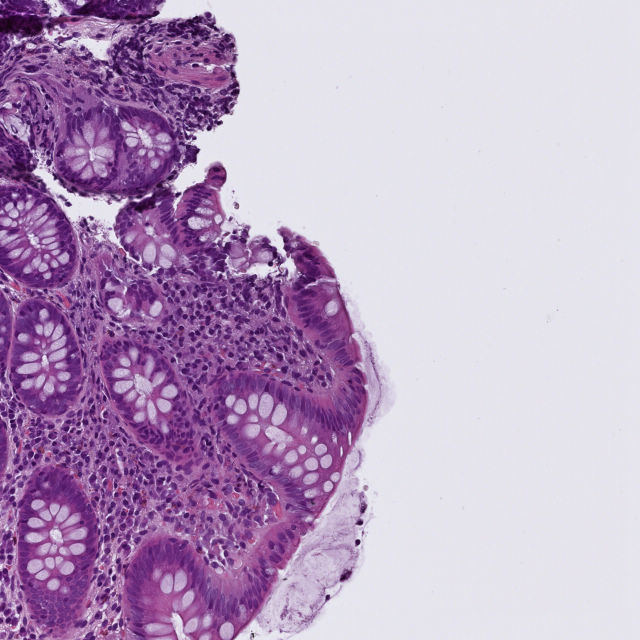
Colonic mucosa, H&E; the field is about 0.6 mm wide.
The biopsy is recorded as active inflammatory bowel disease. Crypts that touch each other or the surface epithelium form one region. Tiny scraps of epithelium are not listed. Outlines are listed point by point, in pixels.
Epithelium:
0,0 0,19 7,26 26,36 38,31 41,21 37,0
65,118 54,156 56,168 85,191 140,199 119,212 114,229 125,251 143,267 218,281 246,274 255,266 283,263 268,239 234,237 224,229 227,218 220,192 227,173 221,164 213,164 174,207 173,194 163,186 163,179 180,160 177,132 164,117 141,107 115,108 92,100
57,0 72,15 116,22 133,21 154,3 154,0
0,187 0,266 39,289 67,283 79,263 79,245 63,210 28,184
98,253 95,276 100,299 107,311 118,320 132,324 159,324 169,319 172,313 167,302 150,281 123,266 110,254
300,235 282,233 294,264 286,306 333,368 333,386 310,395 248,371 222,377 209,390 221,432 280,495 277,519 239,567 221,574 179,537 148,539 124,575 127,639 235,639 262,611 339,487 369,408 369,378 335,272
0,289 0,373 10,365 13,388 31,410 50,417 66,413 80,397 83,375 72,327 58,308 39,299 24,303 14,316
107,341 100,364 109,397 127,426 166,458 190,458 198,437 189,396 171,363 138,338
0,417 0,484 8,464 10,452 10,442 7,434 7,428
46,466 32,476 19,505 17,570 36,625 51,639 66,639 83,625 99,528 80,484
Epithelium makes up about 50% of the tissue, in 10 regions, 7 cut by the border.